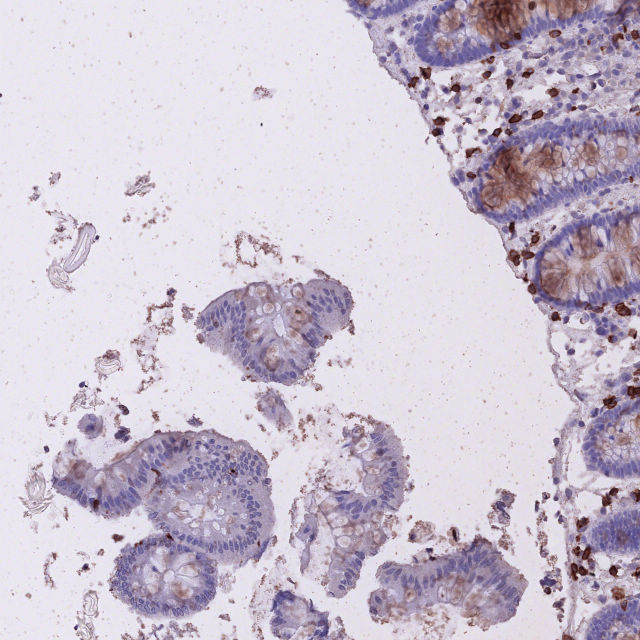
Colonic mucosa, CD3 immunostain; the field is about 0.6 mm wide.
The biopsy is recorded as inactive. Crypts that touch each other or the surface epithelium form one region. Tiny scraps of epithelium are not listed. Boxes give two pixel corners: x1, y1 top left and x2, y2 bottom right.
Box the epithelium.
x1=346 y1=0 x2=428 y2=21
x1=413 y1=0 x2=639 y2=69
x1=473 y1=112 x2=639 y2=228
x1=530 y1=204 x2=639 y2=311
x1=196 y1=278 x2=354 y2=385
x1=50 y1=430 x2=276 y2=619
x1=76 y1=412 x2=108 y2=446
x1=253 y1=387 x2=294 y2=430
x1=295 y1=418 x2=409 y2=599
x1=582 y1=399 x2=639 y2=480
x1=589 y1=508 x2=639 y2=556
x1=271 y1=589 x2=332 y2=639
x1=369 y1=537 x2=527 y2=626
x1=581 y1=599 x2=639 y2=639
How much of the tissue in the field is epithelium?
About 50%.